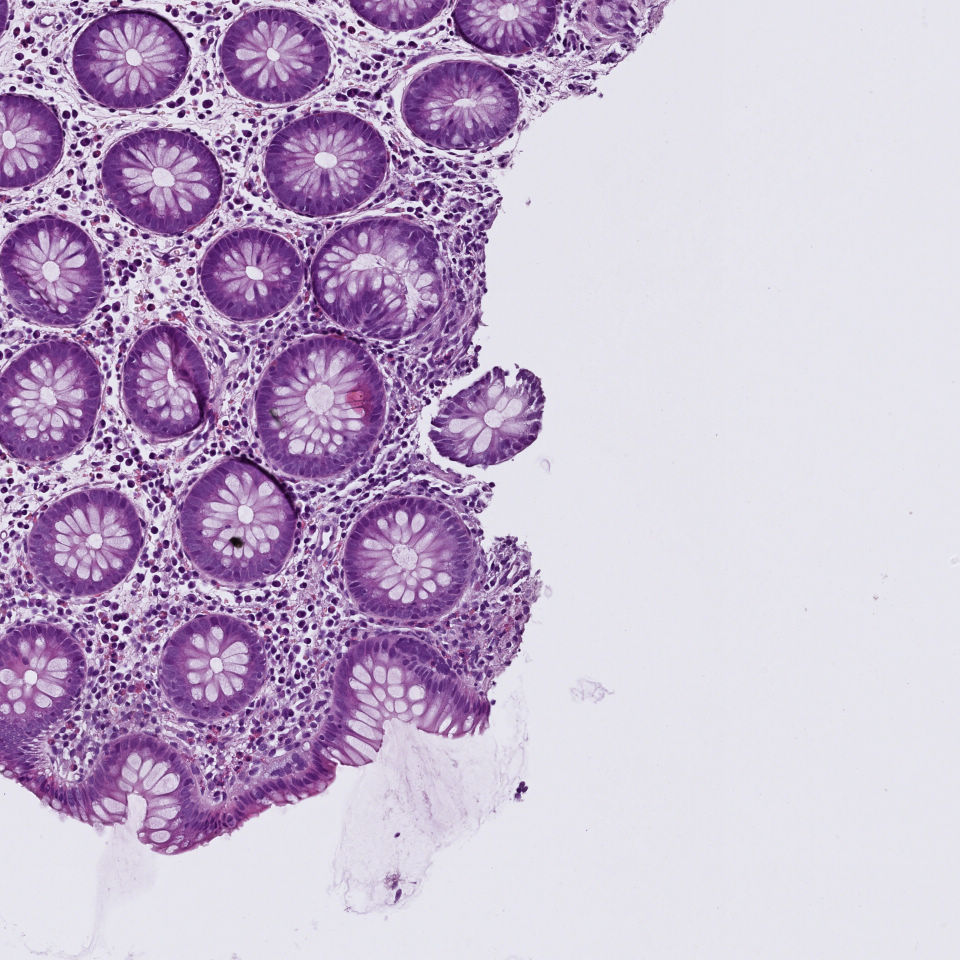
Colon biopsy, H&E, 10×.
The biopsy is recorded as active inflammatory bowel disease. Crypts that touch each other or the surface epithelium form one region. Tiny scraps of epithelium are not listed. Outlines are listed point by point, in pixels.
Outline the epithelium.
0,94 0,188 16,189 38,183 54,170 64,152 65,134 43,102
151,9 112,11 92,23 76,42 74,74 99,103 120,110 143,109 172,95 183,82 192,57 189,45 175,25
256,9 225,35 219,49 225,75 249,99 272,105 299,101 328,73 329,45 316,25 291,9
370,123 347,112 327,111 280,130 266,151 264,167 280,202 299,215 323,218 366,201 389,166 384,140
348,0 352,9 360,17 379,29 395,32 414,30 429,23 440,13 447,0
406,88 402,115 420,139 445,150 461,151 502,139 521,110 510,79 499,69 473,60 441,62 417,75
453,13 454,27 467,43 487,54 510,57 543,44 559,8 557,0 459,0
588,15 599,29 608,34 627,32 638,23 643,1 588,0
46,215 20,225 8,236 0,268 8,294 23,314 44,325 66,327 96,308 105,289 98,251 81,228
116,143 104,159 102,180 109,198 130,220 173,235 200,225 215,209 223,172 213,153 196,138 167,128 144,128
256,227 239,228 221,237 209,249 201,271 205,295 213,307 242,322 260,320 285,308 303,280 301,261 293,247
369,217 325,242 313,261 311,289 335,322 395,342 421,330 445,304 439,245 431,232 401,217
73,342 62,339 32,347 0,378 0,443 13,457 56,460 77,449 91,432 102,402 103,378 95,361
162,324 131,350 123,367 123,397 143,432 179,439 211,414 211,379 197,345 184,331
341,335 306,339 284,351 255,395 257,430 267,457 299,478 343,473 371,448 385,419 387,398 378,366 360,343
540,380 521,369 510,386 506,370 488,371 444,402 431,422 429,437 441,456 469,468 513,458 537,439 542,428 545,395
115,490 74,493 40,517 28,540 29,564 39,581 58,593 86,597 111,590 130,573 144,540 135,506
233,457 194,486 180,510 178,527 187,556 203,571 224,582 245,584 279,571 296,536 299,513 283,481 246,457
391,499 353,527 343,559 346,584 364,612 406,622 438,618 470,582 476,544 444,505
0,642 0,773 57,812 89,825 121,822 129,812 129,796 139,796 146,804 141,840 173,856 239,829 273,805 323,794 339,765 358,767 371,761 357,744 377,751 390,720 456,739 484,731 492,710 490,701 460,680 431,647 403,636 371,638 349,651 339,665 332,705 309,745 287,755 269,776 212,804 200,795 185,758 143,734 109,745 89,776 64,777 48,759 43,735 81,694 87,672 83,651 67,631 44,623 17,629
227,615 201,616 179,629 165,647 161,684 172,705 190,718 231,716 265,682 268,664 259,636
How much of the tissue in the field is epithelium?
About 50%.